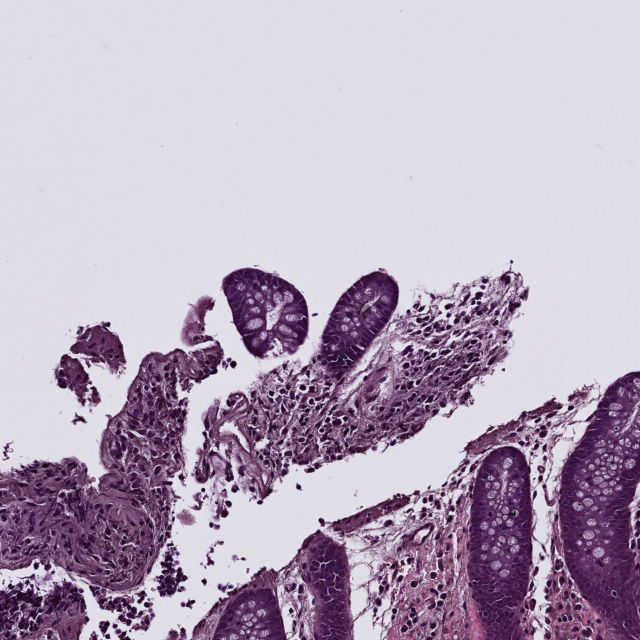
Colonic mucosa, H&E; the field is about 0.6 mm wide.
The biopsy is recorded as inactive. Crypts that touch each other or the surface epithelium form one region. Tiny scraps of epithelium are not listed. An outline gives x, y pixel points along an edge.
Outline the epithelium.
229,275 223,291 247,350 256,357 294,354 304,343 310,324 302,294 287,281 255,268
386,274 375,272 357,281 329,317 318,359 329,377 337,382 345,380 358,366 397,308 400,291
639,371 607,390 561,475 564,557 605,639 639,639 639,570 630,549 639,483
515,447 493,451 474,482 467,571 477,639 526,639 535,525 531,470
277,597 267,588 245,591 226,608 213,639 287,639
319,537 308,550 304,579 315,598 313,637 355,639 349,558 343,546
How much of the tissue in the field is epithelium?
About 25%.